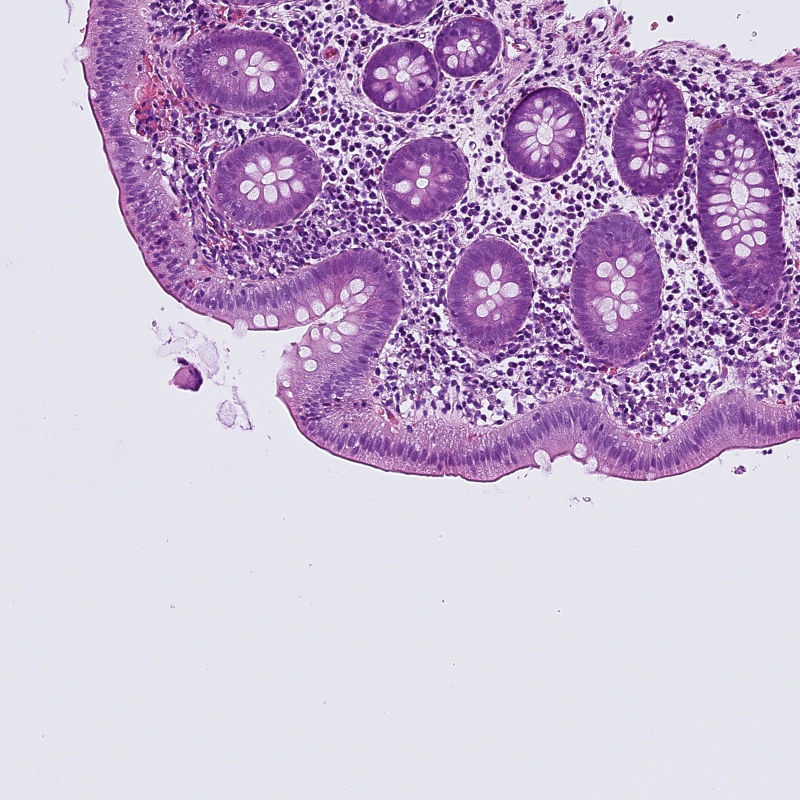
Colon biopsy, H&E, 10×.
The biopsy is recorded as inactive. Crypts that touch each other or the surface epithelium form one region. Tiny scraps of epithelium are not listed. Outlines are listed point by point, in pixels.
Epithelium:
90,1 83,65 121,213 146,265 165,292 203,316 244,324 250,331 307,327 288,356 278,390 301,433 321,449 380,470 475,481 524,469 538,453 554,459 569,455 584,464 594,459 608,476 643,482 696,470 727,450 799,440 799,406 769,405 733,391 715,397 657,442 636,440 596,403 576,397 466,436 428,437 379,421 341,421 338,414 358,412 404,297 398,273 374,253 355,250 258,287 209,274 133,133 129,107 136,101 136,47 146,0
178,53 177,72 187,91 229,111 283,109 295,100 302,86 302,71 292,49 261,31 200,35
357,0 360,8 371,18 394,26 403,26 422,19 431,12 437,1
498,29 488,19 463,17 440,32 433,51 416,41 389,44 365,68 363,88 386,111 404,114 418,110 436,94 441,70 464,79 493,64 502,45
557,87 526,93 504,130 503,148 510,164 532,179 549,180 567,171 586,140 587,127 578,104
659,77 635,88 624,100 612,138 621,178 644,197 665,195 678,184 687,152 683,95
725,117 699,151 699,231 724,288 762,306 776,296 786,265 776,161 752,121
298,140 267,136 230,153 208,185 220,212 253,230 301,214 320,192 322,171 316,154
437,138 415,140 389,160 380,185 388,204 412,221 441,216 467,188 470,173 463,156
495,238 469,248 447,293 453,323 467,344 482,352 499,348 522,326 534,293 521,254
607,214 587,227 577,247 572,306 589,349 621,363 649,344 665,278 649,231 626,215
187,362 180,366 175,373 172,382 182,390 194,392 200,388 204,380 199,369 191,362
Epithelium makes up about 45% of the tissue, in 12 regions, 2 cut by the border.